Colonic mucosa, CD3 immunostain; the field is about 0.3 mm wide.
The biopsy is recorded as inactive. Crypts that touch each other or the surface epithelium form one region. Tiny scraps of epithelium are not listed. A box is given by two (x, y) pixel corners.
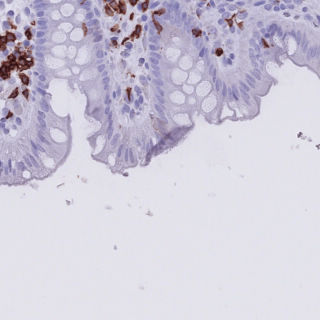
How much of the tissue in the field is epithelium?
About 70%.
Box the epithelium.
(0, 0)-(319, 187)